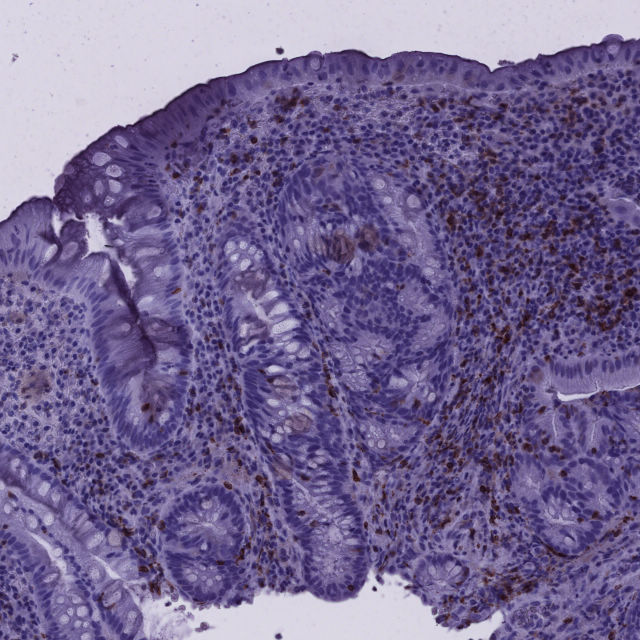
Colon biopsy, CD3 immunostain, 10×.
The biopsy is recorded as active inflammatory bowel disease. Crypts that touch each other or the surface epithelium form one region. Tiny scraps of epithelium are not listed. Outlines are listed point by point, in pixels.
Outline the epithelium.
(639, 39) (610, 34) (599, 43) (518, 63) (501, 60) (494, 70) (440, 52) (379, 57) (357, 49) (315, 51) (198, 84) (158, 113) (110, 129) (64, 165) (52, 198) (32, 196) (0, 222) (0, 277) (29, 280) (75, 300) (90, 328) (97, 374) (116, 432) (146, 452) (179, 427) (191, 374) (191, 330) (182, 310) (184, 269) (163, 172) (183, 138) (228, 108) (283, 85) (440, 82) (469, 89) (515, 88) (573, 78) (606, 65) (639, 65); excluding (75, 215) (96, 214) (100, 217) (116, 218) (118, 220) (115, 225) (109, 228) (108, 238) (114, 246) (114, 250) (120, 260) (130, 270) (131, 279) (129, 281) (126, 279) (117, 262) (104, 251) (89, 250) (85, 225) (83, 222) (74, 219) (73, 217)
(239, 219) (216, 244) (214, 280) (247, 418) (301, 548) (303, 580) (315, 596) (344, 601) (365, 583) (371, 552) (331, 383) (268, 247)
(320, 155) (289, 181) (276, 229) (323, 333) (356, 444) (386, 467) (419, 442) (450, 390) (459, 294) (434, 218) (406, 177) (378, 162)
(639, 348) (540, 358) (524, 377) (517, 419) (529, 451) (502, 485) (553, 549) (582, 552) (614, 517) (639, 510)
(0, 439) (0, 543) (23, 564) (47, 638) (108, 639) (106, 626) (117, 639) (158, 639) (146, 635) (132, 592) (149, 569) (131, 537)
(212, 484) (182, 496) (160, 527) (172, 578) (184, 597) (204, 606) (223, 601) (244, 579) (250, 560) (241, 505)
(433, 549) (416, 561) (409, 587) (413, 594) (432, 606) (447, 606) (459, 598) (469, 585) (471, 569) (457, 554)
(639, 593) (627, 614) (624, 625) (625, 639) (639, 639)
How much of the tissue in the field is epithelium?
About 50%.